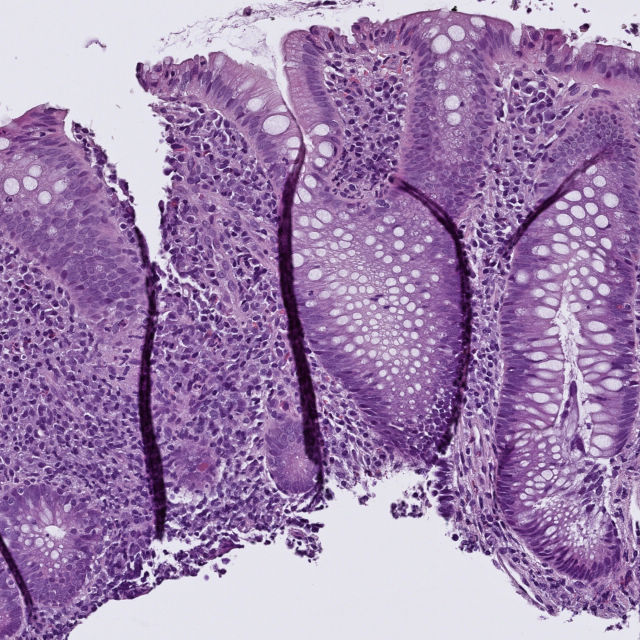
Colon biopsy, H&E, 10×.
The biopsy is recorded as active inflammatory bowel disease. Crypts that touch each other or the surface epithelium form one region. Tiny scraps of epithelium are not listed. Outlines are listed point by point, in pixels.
Epithelium:
(36, 106) (0, 127) (0, 228) (69, 289) (96, 333) (127, 342) (147, 315) (144, 284) (101, 183) (66, 134) (66, 112)
(138, 63) (144, 89) (203, 100) (281, 190) (278, 268) (301, 336) (377, 445) (434, 471) (451, 516) (473, 321) (459, 222) (493, 146) (499, 68) (639, 94) (639, 52) (437, 9) (290, 32) (285, 96) (222, 51); excluding (402, 53) (412, 83) (399, 173) (374, 202) (342, 199) (332, 190) (343, 128) (327, 92) (331, 55)
(608, 99) (578, 109) (546, 156) (499, 319) (494, 500) (535, 556) (584, 582) (622, 559) (600, 462) (629, 453) (639, 408) (639, 143); excluding (564, 303) (578, 324) (579, 340) (575, 343) (577, 351) (575, 363) (581, 373) (583, 382) (590, 388) (586, 396) (581, 399) (578, 397) (578, 388) (575, 384) (572, 384) (568, 391) (566, 390) (566, 369) (569, 360) (561, 338) (561, 328) (556, 322) (561, 315) (561, 307)
(83, 497) (46, 484) (0, 495) (0, 639) (20, 629) (21, 599) (65, 606) (85, 585) (102, 520)
(281, 417) (270, 428) (266, 438) (266, 459) (271, 475) (279, 488) (289, 495) (314, 491) (325, 481) (322, 452) (311, 431) (291, 416)
Epithelium makes up about 50% of the tissue, in 5 regions, 4 cut by the border.